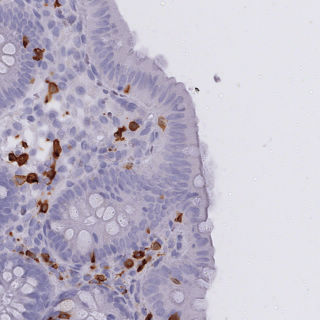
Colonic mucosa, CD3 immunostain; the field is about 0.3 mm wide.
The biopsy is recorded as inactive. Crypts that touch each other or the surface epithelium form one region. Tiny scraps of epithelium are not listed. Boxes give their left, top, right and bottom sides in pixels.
Epithelium makes up about 60% of the tissue, in 4 regions, 4 cut by the border.
Epithelium:
left=0, top=0, right=52, bottom=119
left=43, top=0, right=218, bottom=319
left=0, top=254, right=135, bottom=319
left=0, top=161, right=22, bottom=237